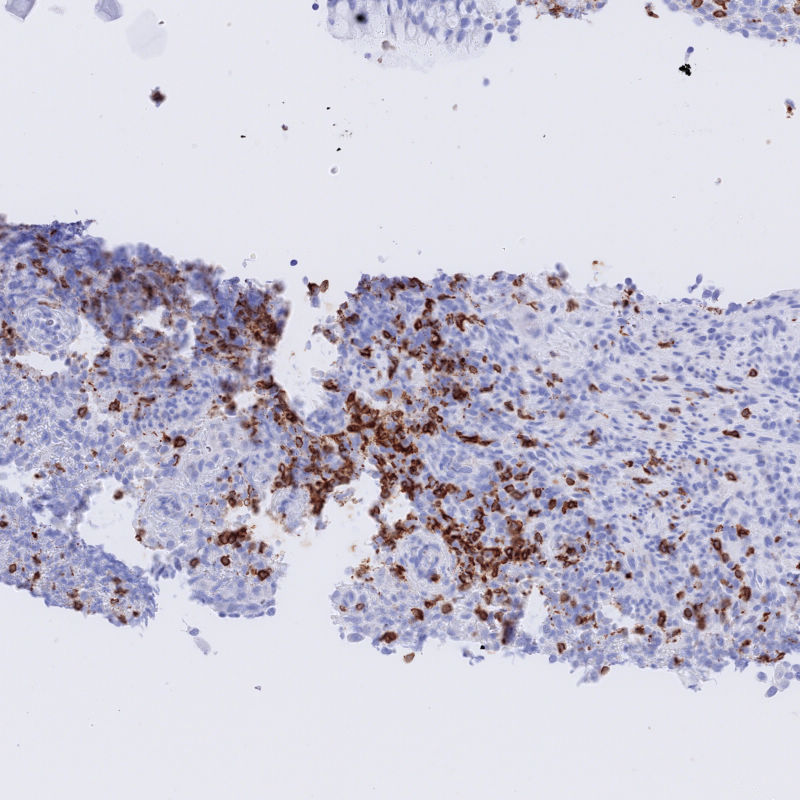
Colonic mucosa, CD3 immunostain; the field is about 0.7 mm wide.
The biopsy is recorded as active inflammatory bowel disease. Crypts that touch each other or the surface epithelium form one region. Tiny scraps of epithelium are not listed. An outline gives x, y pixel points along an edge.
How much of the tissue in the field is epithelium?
Under 5%.
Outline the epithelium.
326,0 327,22 332,27 342,19 350,31 371,36 371,17 378,15 385,25 386,40 396,40 401,25 406,42 419,44 423,35 425,45 432,38 450,52 461,45 467,50 472,44 474,49 485,47 493,30 512,35 521,24 519,0 500,11 496,0